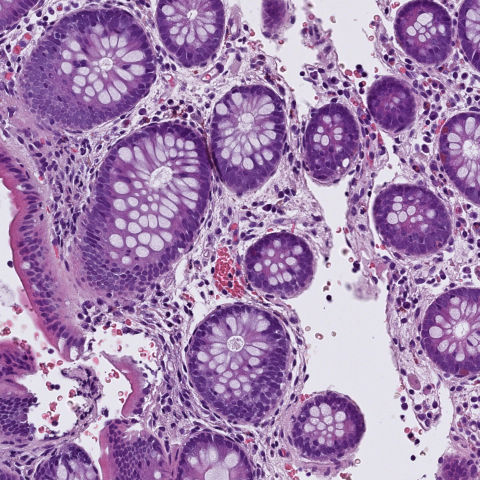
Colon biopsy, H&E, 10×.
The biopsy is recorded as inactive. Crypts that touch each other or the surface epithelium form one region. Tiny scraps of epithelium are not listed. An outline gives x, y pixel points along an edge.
Epithelium makes up about 50% of the tissue, in 18 regions, 11 cut by the border.
Epithelium:
274,91 260,84 229,91 213,111 209,144 176,122 152,124 119,141 92,186 71,255 71,283 52,249 39,183 0,135 0,181 13,205 12,262 31,318 63,358 77,362 88,355 87,340 72,317 73,288 112,298 144,292 172,271 199,235 213,171 240,195 260,188 275,172 287,119
0,33 26,16 39,0 0,0
130,13 79,10 35,46 24,64 19,92 36,122 85,131 131,110 149,93 157,76 156,58
160,0 156,23 163,44 181,65 202,66 216,54 223,39 226,11 222,1
262,0 260,12 261,31 265,36 275,38 281,33 286,19 286,4 283,0
336,103 313,113 303,138 304,160 309,174 321,184 343,176 351,168 360,146 356,120 345,106
386,77 370,89 367,104 378,124 390,131 399,132 413,123 417,104 412,91 404,82
414,0 396,15 396,40 414,60 425,65 438,64 449,56 453,47 450,17 443,7 431,0
463,112 450,119 442,129 439,155 452,184 464,197 479,205 479,113
465,0 458,14 458,35 466,58 479,72 479,0
265,235 248,250 245,274 264,292 295,297 313,279 316,262 304,239 290,232
375,199 375,225 391,247 420,258 433,254 447,243 452,232 448,212 437,196 424,186 395,184
15,339 0,342 0,440 19,443 34,432 28,414 36,398 21,381 35,373 37,360 29,344
34,479 255,479 256,474 246,451 232,439 215,432 189,438 171,461 162,443 148,431 136,430 131,419 142,412 153,384 148,374 131,357 116,359 108,355 107,360 127,380 131,391 122,416 108,421 101,431 99,463 82,448 68,444 41,464
234,303 215,310 198,325 187,367 195,390 232,421 252,424 267,417 284,395 291,346 272,314
459,287 443,293 428,308 421,328 422,347 431,361 442,371 461,377 479,373 479,288
335,392 309,400 292,422 292,443 303,455 315,461 351,452 364,437 366,423 363,415 348,398
441,462 441,473 446,479 472,479 477,475 477,469 472,461 462,456 446,456